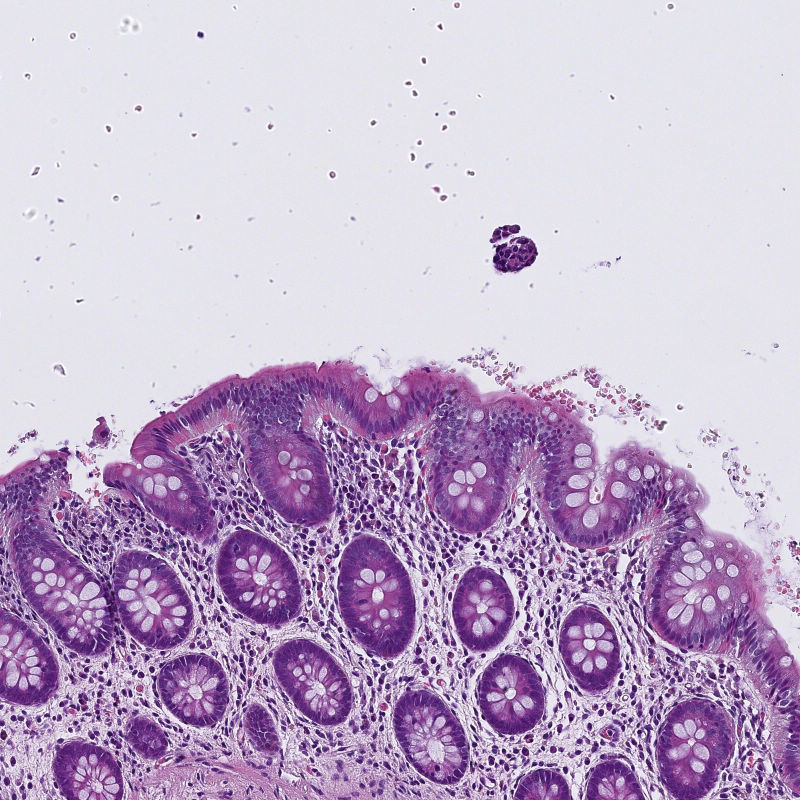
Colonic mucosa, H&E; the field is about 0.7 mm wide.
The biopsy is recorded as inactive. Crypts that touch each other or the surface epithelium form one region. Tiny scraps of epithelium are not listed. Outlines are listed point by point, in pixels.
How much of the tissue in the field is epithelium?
About 50%.
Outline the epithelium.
104,470 107,485 205,539 215,518 179,446 230,424 244,440 248,470 286,520 315,526 335,504 314,435 320,415 377,440 431,421 424,442 430,494 460,531 489,528 525,467 546,523 572,546 602,548 655,529 662,544 650,569 648,604 658,634 742,667 769,709 775,763 799,793 799,666 767,617 759,559 704,523 706,503 691,474 638,445 610,455 594,500 597,448 581,415 557,402 481,393 463,375 411,371 383,392 345,363 269,367 228,377 150,422 134,440 131,459
0,477 0,525 9,531 20,587 68,648 88,657 102,655 113,641 118,614 129,633 148,647 171,649 187,639 195,611 169,565 146,552 129,551 116,564 110,589 55,539 47,507 68,477 65,450 42,452
103,416 100,416 97,419 97,424 93,430 91,440 87,445 89,448 97,446 106,448 111,441 113,435
0,607 0,695 23,706 44,704 60,680 54,653 29,625
233,534 222,546 217,560 219,585 227,600 259,624 289,623 302,607 303,592 294,563 266,537 249,530
284,644 274,656 274,671 297,708 313,722 325,727 343,723 352,709 354,695 352,684 342,667 327,651 308,639 295,639
363,536 345,550 340,563 340,614 360,644 377,656 391,659 405,650 414,635 417,604 407,570 388,546 377,538
475,567 458,585 452,617 463,644 483,652 495,648 506,638 516,609 506,582 489,569
580,607 562,626 559,651 581,688 599,693 607,689 618,674 621,647 614,625 601,611
59,750 53,774 66,799 123,798 123,773 108,751 81,740 74,740
131,720 126,727 126,737 134,749 149,760 155,761 164,757 169,744 164,731 146,717 138,715
191,653 170,661 162,669 158,688 165,706 177,719 202,729 223,718 230,686 217,661
254,704 246,713 244,731 254,747 263,751 275,749 279,746 276,724 265,707
409,691 395,706 396,739 417,772 437,785 452,787 465,775 471,757 464,728 438,696 427,690
503,655 485,670 478,686 478,704 484,718 496,731 518,735 538,723 546,706 546,694 540,677 528,661
585,798 646,799 635,773 619,761 603,762 593,770
706,700 680,704 668,715 659,736 657,763 676,799 705,797 734,749 735,731 727,714
513,799 573,799 564,777 550,769 532,772 519,785